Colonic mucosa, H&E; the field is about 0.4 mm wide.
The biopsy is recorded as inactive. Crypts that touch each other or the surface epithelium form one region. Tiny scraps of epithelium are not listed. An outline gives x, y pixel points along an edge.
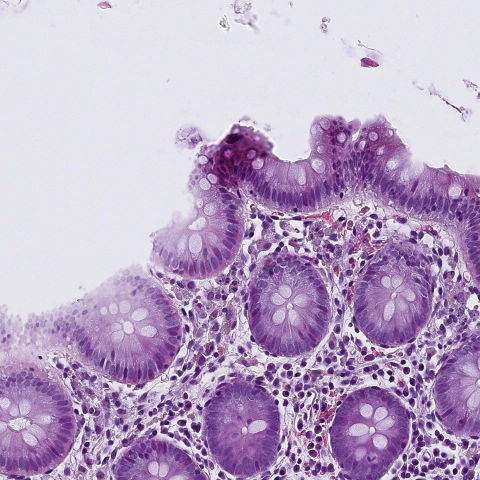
Epithelium makes up about 55% of the tissue, in 9 regions, 7 cut by the border.
Epithelium:
152,243 153,258 164,269 207,279 236,256 247,199 306,214 362,198 450,232 479,288 479,176 429,166 417,169 399,137 379,119 362,125 322,117 313,125 310,155 299,161 280,159 254,131 241,127 199,165 196,217 203,225 166,229
282,251 271,254 251,280 248,323 261,347 278,357 295,358 320,344 332,310 318,270 300,255
407,242 389,242 379,250 353,289 354,320 380,347 415,338 433,307 438,282 434,259
9,358 0,364 0,474 36,475 70,452 76,434 73,405 39,364
182,323 157,283 127,270 115,280 111,298 33,314 25,324 18,315 0,312 0,353 14,345 62,349 111,381 143,385 162,375 179,352
235,380 220,386 205,406 204,433 216,461 229,473 249,478 275,462 282,417 266,390
479,328 445,359 434,384 440,421 461,436 479,436
115,469 115,479 208,479 185,450 155,438 138,440
365,387 345,398 336,412 331,446 338,464 352,479 380,479 405,449 411,420 394,395 380,387